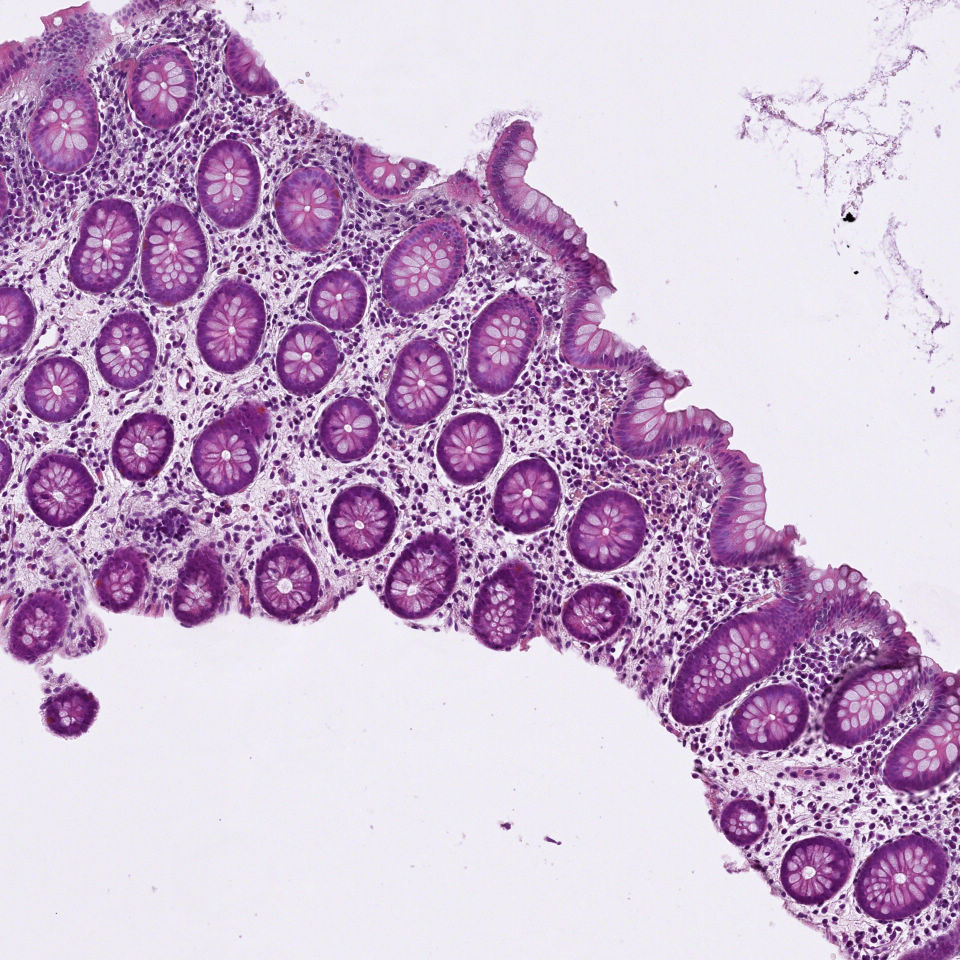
Colon biopsy, H&E, 10×.
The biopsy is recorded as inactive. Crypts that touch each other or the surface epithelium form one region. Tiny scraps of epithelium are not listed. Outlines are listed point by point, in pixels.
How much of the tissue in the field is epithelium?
About 45%.
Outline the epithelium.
211,0 131,0 111,15 73,6 44,18 39,36 0,45 0,96 23,86 39,93 28,138 43,166 70,173 86,165 98,146 99,108 87,70 114,40 112,19 127,28 164,7
160,45 136,61 128,92 139,119 153,128 166,129 179,124 194,104 197,77 184,51
233,35 227,42 225,59 227,71 235,85 254,96 272,93 277,87 277,82 259,54 241,36
515,121 494,145 486,179 505,225 546,253 564,274 560,345 567,361 586,370 616,371 628,379 629,392 614,429 615,441 624,453 645,460 681,447 697,447 715,464 722,478 722,494 709,540 717,558 736,568 764,564 781,568 782,589 774,601 722,624 687,656 672,688 673,716 687,726 703,724 750,685 773,673 796,643 832,629 864,629 878,645 870,662 853,671 833,695 824,730 836,745 860,744 918,694 928,693 925,719 893,748 884,778 904,792 939,785 959,769 959,671 946,671 924,655 902,616 878,593 863,591 859,571 847,565 815,567 795,554 799,537 792,527 776,530 766,523 763,474 744,452 729,447 734,431 729,423 695,406 666,410 665,401 687,387 689,379 670,374 640,347 608,336 600,326 607,266 589,250 587,234 574,218 524,180 537,144 530,123
95,203 80,224 69,261 69,276 78,288 94,295 118,288 128,278 141,241 142,282 155,301 172,306 199,290 209,266 209,249 188,209 177,203 159,208 142,238 130,204 120,199
226,139 202,158 196,183 198,198 208,216 217,225 232,230 246,225 259,209 262,177 250,149 240,141
304,167 282,182 275,197 275,215 281,232 293,247 315,253 337,233 343,217 343,202 330,174
352,155 357,179 368,193 381,199 408,197 426,179 431,170 428,163 414,158 403,158 394,162 388,155 368,144 357,146
453,218 435,219 417,227 394,248 382,270 383,293 389,305 406,314 417,313 434,305 454,287 466,263 468,246 463,229
13,286 0,287 0,354 2,355 18,350 30,338 37,319 37,312 25,292
51,356 30,374 24,384 24,401 39,418 62,423 80,412 89,398 90,382 79,363 69,357
134,312 114,316 95,342 98,371 106,382 124,391 134,390 151,378 158,355 152,329
241,281 220,286 204,305 196,325 196,343 203,359 212,369 226,375 245,369 254,360 267,322 262,299
347,269 326,273 312,289 309,309 318,324 293,327 280,342 277,376 294,394 319,392 335,375 339,351 327,329 344,332 363,318 368,293 359,276
428,339 417,339 403,348 386,395 391,415 411,427 436,417 446,408 454,392 450,358 441,346
518,294 498,298 480,314 471,329 467,370 473,383 492,396 508,391 515,384 541,330 537,309
0,439 0,494 10,480 14,469 10,447
50,453 30,471 26,498 43,522 65,528 78,522 90,509 97,488 77,459 62,453
153,410 141,412 128,419 118,430 112,443 113,463 119,473 128,480 144,482 155,477 163,469 173,451 174,429 165,416
254,402 233,407 194,442 191,462 195,473 213,494 224,497 243,491 258,474 259,448 271,420
355,397 343,397 331,404 319,422 323,447 333,458 344,463 364,458 379,438 379,422 373,409
371,485 344,490 332,504 328,531 335,547 356,560 380,553 392,539 398,520 392,501
482,413 467,413 454,419 442,432 437,445 441,467 451,480 464,486 483,480 504,451 498,425
543,459 527,459 510,467 497,484 493,511 508,531 518,535 539,531 551,522 560,505 562,488 558,476
619,489 607,489 587,499 569,529 569,549 589,570 603,573 618,569 643,546 647,532 643,508
52,593 31,596 14,616 9,632 9,646 12,653 23,661 32,662 49,653 66,630 68,610 61,599
132,547 117,550 97,573 96,594 103,606 116,613 131,609 146,585 147,565 143,555
208,546 187,556 174,588 173,613 187,627 200,625 212,618 221,609 226,597 222,562 218,554
278,544 258,561 255,591 270,616 291,621 317,603 321,582 318,570 301,548
443,535 420,536 406,547 391,568 385,582 384,600 399,617 427,618 454,590 459,577 458,556 454,544
520,561 504,564 483,583 476,596 472,630 486,647 495,651 511,648 520,639 530,616 534,578 528,566
617,588 592,584 579,590 562,612 562,623 570,635 585,643 601,642 614,635 630,611
68,688 48,701 46,721 54,733 75,737 86,732 97,714 98,703 89,692
803,691 790,684 778,684 747,697 732,718 735,747 744,753 772,752 796,742 810,714
737,799 723,810 720,828 729,841 737,846 747,847 763,835 768,824 768,816 764,808 756,802
831,837 815,836 801,840 783,858 780,880 788,895 801,904 821,905 834,897 850,876 852,855 840,841
938,843 913,834 878,848 855,882 855,897 864,913 882,923 898,922 928,907 949,868
959,902 959,917 947,934 908,952 900,959 950,959 959,948